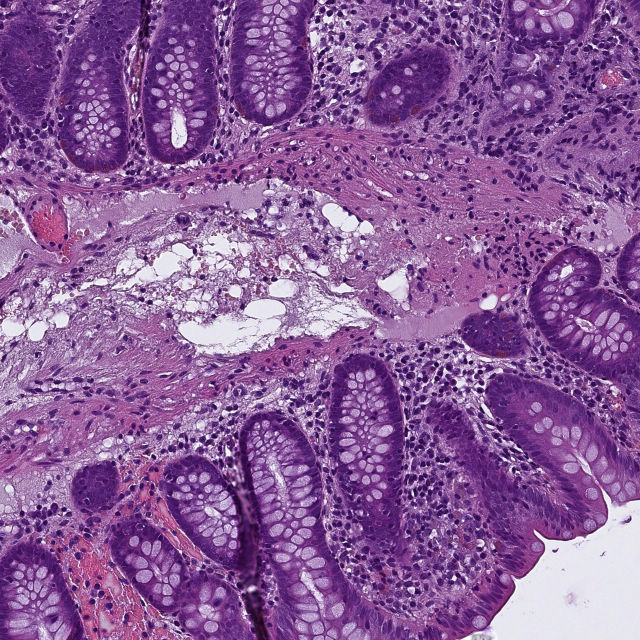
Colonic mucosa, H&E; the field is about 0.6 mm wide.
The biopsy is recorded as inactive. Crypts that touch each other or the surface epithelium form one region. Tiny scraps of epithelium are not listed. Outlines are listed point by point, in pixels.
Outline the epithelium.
(51, 0) (18, 0) (18, 17) (1, 36) (0, 80) (15, 110) (30, 124) (44, 116) (57, 73) (55, 45) (43, 21)
(146, 0) (92, 0) (67, 53) (58, 137) (72, 164) (85, 172) (105, 175) (118, 170) (127, 159) (130, 110) (124, 55)
(215, 0) (167, 0) (142, 94) (146, 144) (163, 163) (194, 160) (215, 130)
(237, 0) (232, 96) (248, 120) (277, 125) (301, 110) (312, 89) (308, 21) (316, 0)
(447, 53) (424, 46) (390, 62) (360, 100) (367, 123) (374, 128) (395, 127) (431, 105) (455, 77)
(602, 0) (506, 0) (508, 38) (497, 61) (498, 83) (483, 126) (486, 133) (534, 121) (554, 107) (556, 67) (568, 44) (585, 34)
(568, 247) (533, 283) (532, 318) (563, 357) (621, 391) (639, 448) (639, 315) (601, 286) (592, 251)
(639, 230) (625, 245) (617, 262) (620, 287) (639, 306)
(639, 450) (619, 447) (597, 417) (571, 396) (542, 382) (500, 374) (486, 389) (487, 405) (551, 479) (549, 493) (514, 479) (457, 405) (433, 401) (426, 419) (455, 453) (481, 499) (493, 536) (494, 565) (472, 591) (419, 620) (379, 608) (343, 575) (324, 526) (319, 464) (305, 433) (277, 411) (253, 415) (240, 431) (238, 459) (250, 518) (237, 490) (205, 458) (177, 458) (159, 480) (176, 523) (214, 562) (240, 573) (250, 570) (263, 552) (278, 589) (268, 630) (253, 631) (233, 588) (216, 576) (191, 573) (172, 541) (147, 520) (130, 516) (118, 521) (109, 548) (145, 601) (175, 619) (190, 639) (463, 639) (489, 628) (515, 592) (515, 581) (538, 563) (545, 540) (567, 542) (601, 528) (609, 515) (606, 496) (617, 506) (639, 501)
(357, 354) (334, 372) (328, 416) (331, 460) (351, 519) (366, 541) (399, 557) (405, 546) (403, 411) (385, 364)
(462, 322) (461, 336) (464, 341) (483, 355) (491, 358) (513, 358) (525, 350) (525, 333) (519, 320) (511, 314) (490, 309) (472, 309)
(111, 458) (86, 465) (74, 476) (70, 498) (75, 509) (83, 514) (102, 513) (115, 503) (121, 478)
(11, 547) (0, 561) (0, 639) (88, 639) (58, 560) (36, 542)
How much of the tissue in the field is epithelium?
About 35%.